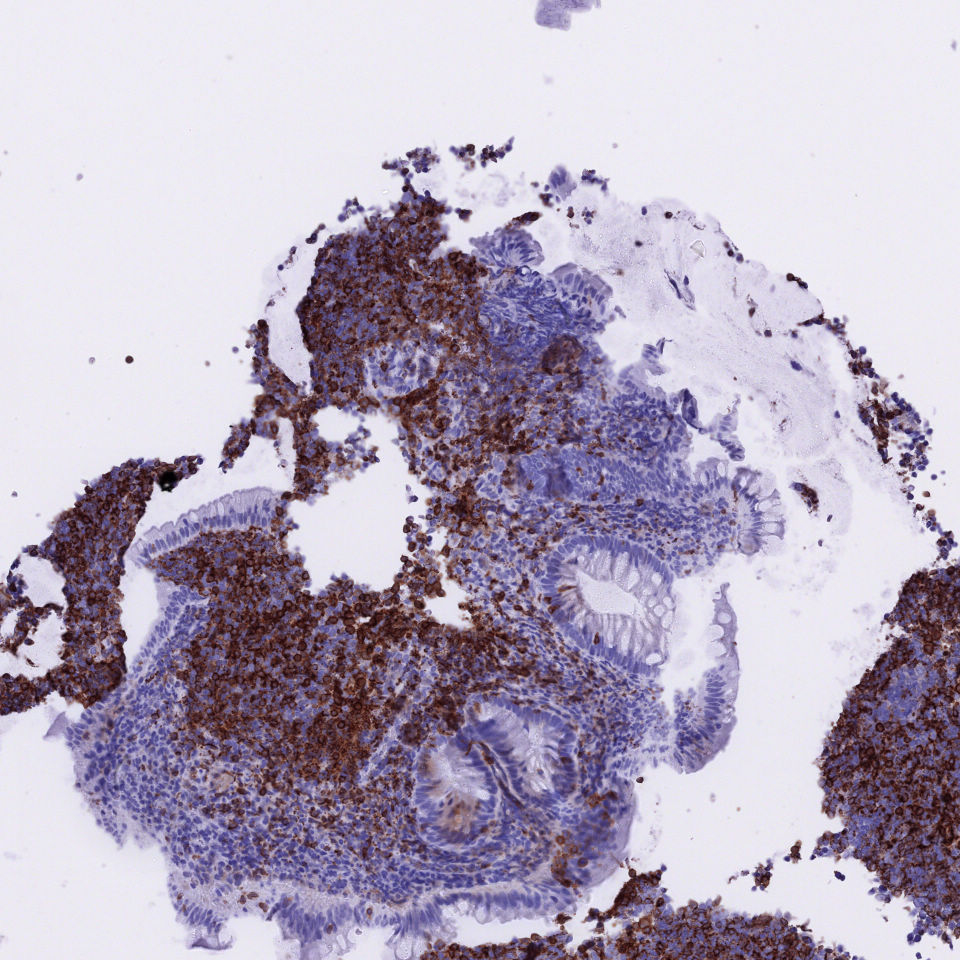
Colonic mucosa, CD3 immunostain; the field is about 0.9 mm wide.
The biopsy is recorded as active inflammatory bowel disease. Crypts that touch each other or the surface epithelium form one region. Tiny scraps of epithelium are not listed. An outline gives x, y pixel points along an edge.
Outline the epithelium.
469,239 472,253 497,267 532,270 545,259 538,241 521,228 502,227 492,234
515,465 517,485 548,499 634,501 649,496 660,501 698,503 718,497 731,497 743,512 741,551 748,557 764,549 767,537 782,539 785,535 784,521 765,522 762,519 763,513 758,508 760,492 749,493 759,475 758,471 739,467 731,480 727,476 728,462 709,458 698,465 694,475 696,480 691,479 690,468 685,463 692,440 688,425 701,434 709,433 711,439 718,441 734,461 741,461 745,450 734,434 737,429 735,409 730,408 720,416 718,423 707,428 699,421 697,401 687,389 667,396 660,387 654,388 646,383 646,370 654,375 664,372 658,363 665,343 663,338 655,344 646,343 641,354 642,360 624,368 615,382 617,388 630,398 652,406 665,415 674,415 671,437 650,468 583,446 545,447 519,458
548,274 556,288 584,298 599,313 606,312 612,289 597,274 573,263 565,263
278,493 265,487 255,487 224,494 182,513 175,520 152,526 131,548 129,558 135,567 154,574 158,616 132,659 127,676 113,690 111,696 90,705 76,720 63,712 60,713 47,733 50,737 64,740 74,760 73,768 79,787 86,786 95,774 95,756 91,750 91,738 96,724 94,713 113,706 130,693 152,656 161,649 182,608 202,599 191,586 174,584 160,574 161,556 190,539 216,530 266,529 281,524 287,516 288,504
555,548 540,590 565,635 625,673 660,674 670,657 663,620 677,600 669,567 617,537 579,535; excluding 576,571 579,569 596,580 608,581 614,578 617,559 623,558 627,564 621,575 619,586 628,592 633,592 638,598 642,596 643,587 652,589 652,593 645,602 647,608 646,618 650,628 645,629 643,634 638,634 635,620 628,615 623,615 621,617 622,626 618,629 616,627 618,618 614,614 608,617 608,627 605,628 603,616 593,611 584,599 580,584 576,578
725,597 716,602 713,622 724,629 720,641 726,652 720,658 720,666 704,675 705,684 699,687 695,719 677,736 673,745 659,744 647,748 651,754 657,750 661,753 668,751 670,763 686,773 696,772 711,761 728,743 736,723 733,703 739,677 735,641 737,627 735,614
644,763 636,751 618,757 604,774 604,788 581,803 571,801 576,766 575,733 569,724 506,695 479,695 467,708 471,729 506,765 518,796 537,806 555,827 556,857 550,871 524,890 456,892 433,897 406,911 304,896 272,882 248,885 232,900 220,901 210,893 203,895 174,870 166,887 175,919 190,933 194,948 223,951 232,945 230,937 223,938 229,920 258,911 265,921 277,923 286,941 298,942 301,959 321,959 335,946 340,951 349,950 348,936 355,927 390,928 393,934 386,945 395,952 408,939 414,943 451,940 457,934 442,910 462,901 483,924 492,916 502,923 548,919 557,912 576,908 625,856 637,812 634,784 629,777 638,774
436,733 422,748 411,788 419,829 433,843 468,845 485,834 493,819 496,783 468,738
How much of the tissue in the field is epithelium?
About 15%.